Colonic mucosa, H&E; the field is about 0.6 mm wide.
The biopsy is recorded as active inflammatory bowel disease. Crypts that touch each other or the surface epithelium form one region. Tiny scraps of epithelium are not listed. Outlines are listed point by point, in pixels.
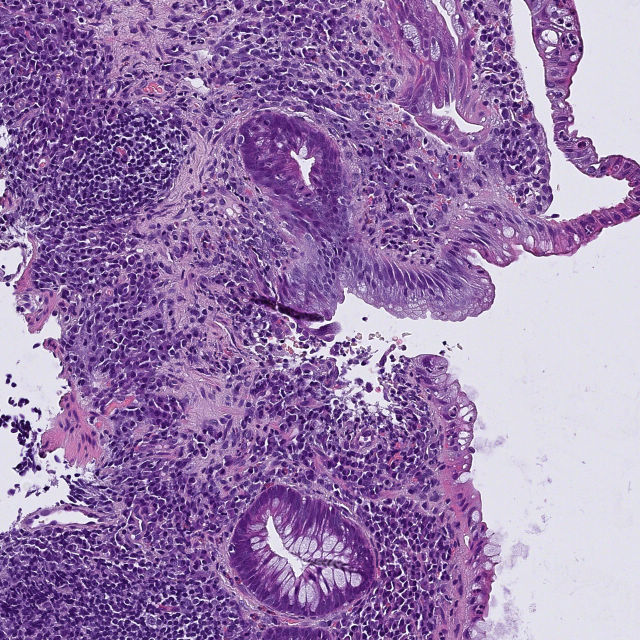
Epithelium:
572,0 523,0 543,61 554,140 572,163 591,175 625,180 629,189 622,202 561,222 529,218 509,205 479,206 459,223 434,260 401,264 364,242 354,186 334,143 304,121 262,113 240,127 238,141 247,172 286,222 292,268 286,277 277,275 250,250 244,277 250,290 326,342 341,331 332,319 347,293 399,319 424,318 429,312 436,320 461,322 488,311 496,297 489,272 474,262 477,257 499,265 518,248 539,257 566,255 604,229 637,217 639,164 621,155 600,157 587,138 569,130 574,121 568,98 583,53
381,4 370,30 387,41 409,68 399,102 447,143 464,152 477,148 491,133 493,117 475,83 473,34 461,0; excluding 433,108 435,107 438,109 441,109 443,107 448,107 452,102 454,102 455,103 455,110 457,114 467,123 472,125 478,125 481,127 481,129 474,132 462,131 452,118 446,115 440,116 435,114 433,112
428,354 419,361 415,373 441,418 445,437 442,483 459,530 468,539 467,566 472,585 466,601 469,615 460,639 487,639 483,623 490,608 496,562 488,552 492,538 483,520 482,498 469,476 478,412 459,383 450,376 447,359
276,485 241,518 230,565 242,592 285,614 325,617 371,587 374,555 363,532 337,508; excluding 269,519 272,520 276,532 282,541 283,547 290,554 296,557 303,563 301,569 302,572 299,576 295,574 288,560 275,552 268,543 269,533 267,529 267,523
263,635 263,639 332,639 324,630 302,625 272,627
Epithelium makes up about 25% of the tissue, in 5 regions, 4 cut by the border.